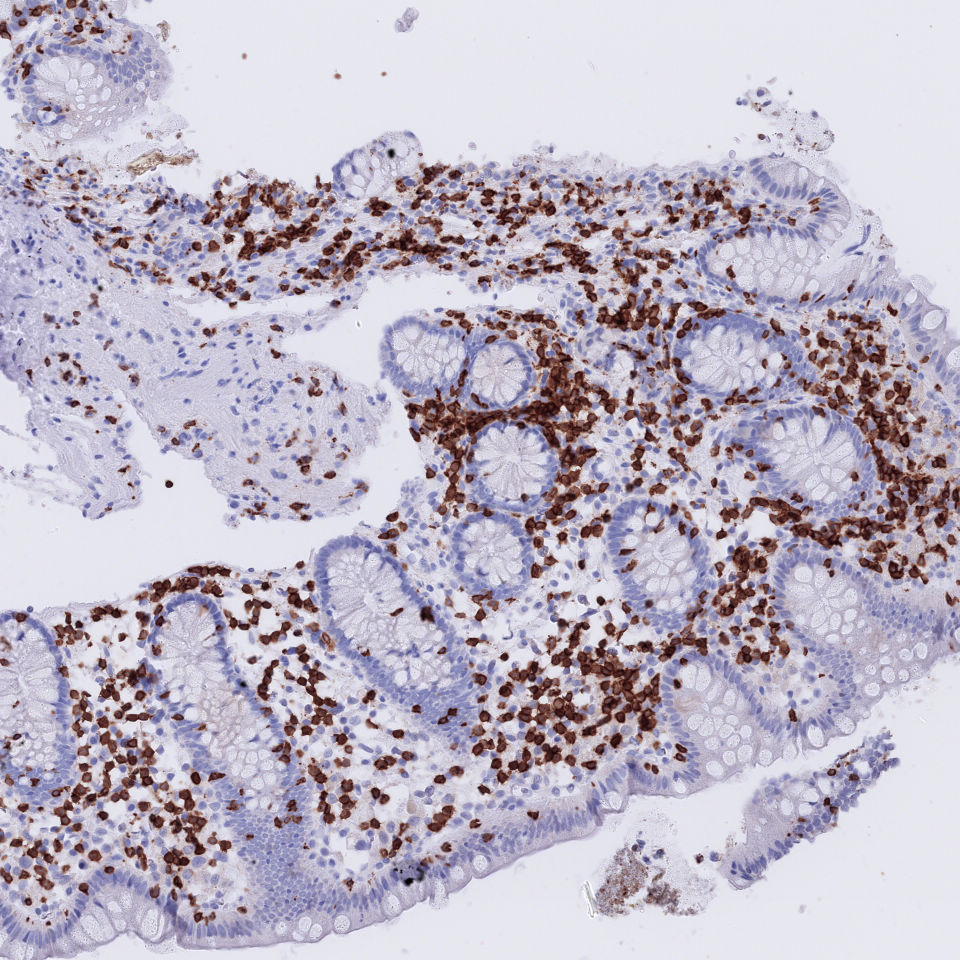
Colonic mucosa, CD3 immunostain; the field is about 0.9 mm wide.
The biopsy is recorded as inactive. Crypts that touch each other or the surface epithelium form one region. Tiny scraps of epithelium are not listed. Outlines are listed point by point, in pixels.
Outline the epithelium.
0,38 11,40 26,30 41,16 48,0 0,0
157,37 115,16 111,21 123,35 118,50 78,40 37,48 22,67 22,121 65,148 146,114 146,100 159,102 172,82 173,68
417,136 410,130 388,131 349,151 331,169 336,193 349,203 359,203 412,178 422,154
751,157 744,168 771,199 806,206 808,215 797,223 716,230 695,253 705,278 755,306 795,316 849,306 884,310 900,323 911,357 959,408 959,338 947,325 949,313 900,275 886,235 878,235 868,217 857,221 851,202 827,176 775,151
380,344 385,375 411,398 506,408 522,400 534,381 533,364 515,341 466,325 406,316 387,328
672,349 678,380 716,401 761,402 818,384 803,346 778,326 740,311 701,310 682,325
484,422 467,440 465,482 483,507 463,518 449,539 451,570 461,589 492,605 517,600 537,576 533,538 521,518 552,497 561,476 551,439 522,419
634,498 609,519 606,557 626,615 635,626 661,636 703,611 712,587 711,550 675,508
732,427 728,447 755,466 772,498 802,514 848,520 874,496 879,464 867,439 825,407 774,409
0,613 0,776 24,801 52,805 66,794 78,760 69,670 48,627
959,598 891,592 836,553 791,547 776,559 765,591 771,616 826,683 814,712 787,711 729,658 689,650 657,682 671,766 618,760 579,795 468,831 438,853 407,857 355,885 314,862 315,788 280,714 237,664 222,609 202,593 180,593 154,619 146,678 173,739 215,795 245,875 245,902 221,915 189,914 175,892 126,865 106,864 77,885 55,920 38,923 0,888 0,958 71,959 122,935 184,950 316,944 389,923 418,903 434,905 440,892 448,899 521,858 589,839 609,815 625,813 633,796 682,799 755,768 765,753 773,763 789,749 821,751 852,735 885,694 959,655
330,541 314,558 338,651 447,750 469,753 485,682 463,639 389,551 361,535
891,734 885,731 865,738 818,770 785,771 756,790 743,814 744,842 728,846 715,861 728,884 737,891 750,888 802,840 812,844 831,831 839,814 854,808 881,773 899,763 888,755 894,749 885,741
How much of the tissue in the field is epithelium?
About 35%.